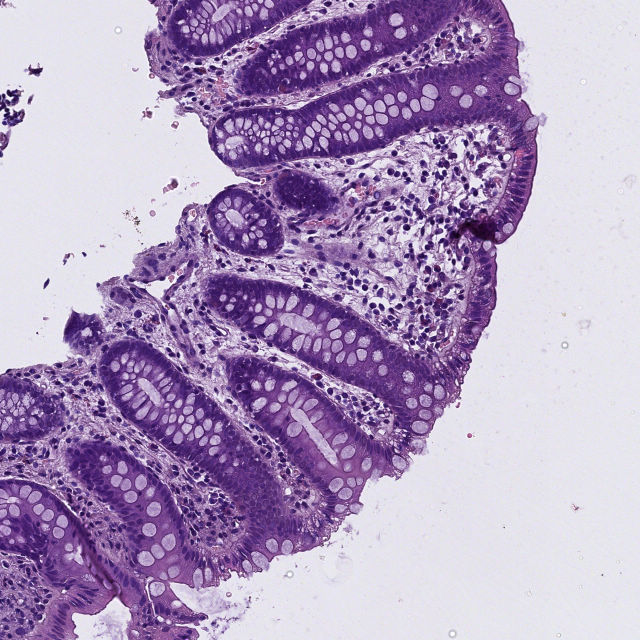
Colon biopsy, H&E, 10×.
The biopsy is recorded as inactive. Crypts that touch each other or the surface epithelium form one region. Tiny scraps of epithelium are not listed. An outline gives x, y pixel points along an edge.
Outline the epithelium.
501,0 382,2 290,32 238,71 250,97 303,92 410,51 453,18 470,19 483,30 487,45 467,60 374,77 301,108 235,110 209,134 217,157 242,170 365,154 422,129 498,125 509,139 510,169 495,207 462,231 467,242 457,254 469,273 457,334 443,353 418,358 352,310 298,286 229,273 205,282 206,303 229,325 372,393 394,414 393,430 376,439 306,378 249,354 225,362 232,396 313,487 316,501 306,514 287,505 272,469 214,400 151,345 117,342 99,365 114,405 210,476 238,508 245,532 214,549 197,546 165,484 106,441 77,444 65,464 122,520 124,561 112,560 47,488 3,479 0,550 34,561 59,593 31,639 72,639 74,614 93,616 115,598 130,615 128,639 195,639 208,616 185,603 173,584 206,589 233,572 247,576 276,557 322,546 353,513 368,481 408,466 451,402 491,320 498,246 522,220 538,166 539,125 522,97 520,44
168,34 182,54 211,57 278,25 315,0 187,0 172,15
210,203 210,226 218,241 231,251 263,258 282,246 285,238 278,217 251,193 229,187
274,185 279,201 292,210 312,216 327,215 337,208 338,198 333,190 311,174 289,171
0,377 0,442 35,441 65,422 67,409 58,395 31,382
73,313 65,326 65,340 75,352 85,356 89,355 102,341 101,322 95,315
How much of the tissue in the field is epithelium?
About 55%.